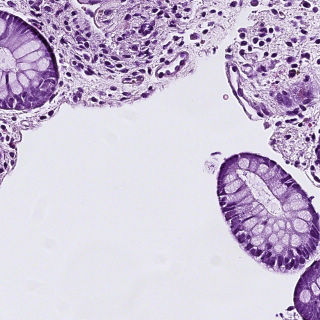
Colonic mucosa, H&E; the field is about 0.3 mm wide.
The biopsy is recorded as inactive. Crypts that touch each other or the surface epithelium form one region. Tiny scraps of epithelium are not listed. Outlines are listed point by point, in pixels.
Epithelium:
0,10 0,109 30,111 55,93 60,77 57,59 35,27
231,156 219,170 217,195 236,240 276,271 301,267 319,248 312,198 273,159 253,152; excluding 238,172 242,171 245,174 253,174 257,176 279,202 282,213 279,216 276,216 267,209 266,204 253,195 247,182 239,175
319,260 301,276 294,289 293,303 303,319 319,319
Epithelium makes up about 30% of the tissue, in 3 regions, 3 cut by the border.